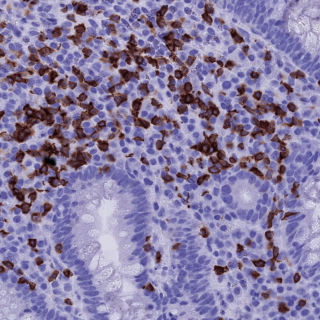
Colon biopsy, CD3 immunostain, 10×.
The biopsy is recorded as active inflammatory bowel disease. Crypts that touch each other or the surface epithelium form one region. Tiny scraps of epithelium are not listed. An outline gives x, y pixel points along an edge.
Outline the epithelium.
(212, 0) (319, 86) (319, 0)
(62, 177) (51, 194) (50, 238) (88, 319) (226, 319) (214, 260) (188, 209) (173, 206) (159, 221) (168, 264) (157, 272) (152, 196) (141, 180) (113, 164)
(242, 170) (226, 180) (221, 190) (221, 198) (237, 218) (257, 223) (269, 208) (274, 194) (269, 183) (258, 174)
(307, 141) (292, 149) (284, 167) (281, 239) (291, 267) (319, 289) (319, 147)
(0, 264) (0, 319) (71, 319) (29, 279)
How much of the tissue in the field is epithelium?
About 35%.